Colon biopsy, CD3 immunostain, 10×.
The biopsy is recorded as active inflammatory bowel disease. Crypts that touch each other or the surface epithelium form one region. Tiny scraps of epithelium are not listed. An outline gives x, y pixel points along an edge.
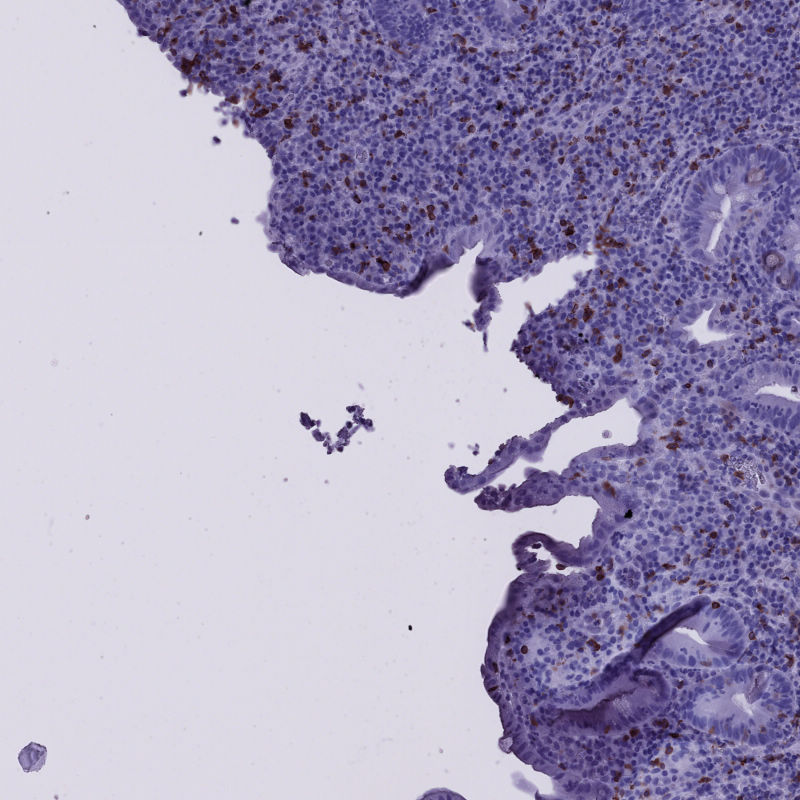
Epithelium makes up about 20% of the tissue, in 11 regions, 6 cut by the border.
Epithelium:
(374, 19) (387, 38) (421, 47) (430, 44) (444, 15) (446, 0) (372, 0)
(463, 0) (475, 18) (495, 37) (514, 35) (537, 12) (536, 0)
(630, 22) (654, 33) (680, 27) (687, 22) (695, 0) (634, 0)
(490, 219) (474, 220) (459, 230) (439, 252) (429, 257) (422, 267) (423, 276) (431, 278) (451, 268) (467, 252) (479, 249) (470, 288) (479, 305) (474, 317) (481, 329) (485, 328) (487, 314) (500, 303) (497, 286) (505, 278) (504, 227) (499, 222)
(736, 148) (692, 182) (678, 219) (690, 255) (712, 264) (728, 254) (741, 226) (765, 210) (755, 244) (761, 267) (778, 287) (799, 293) (799, 175) (771, 148)
(745, 331) (721, 315) (720, 299) (707, 297) (686, 304) (667, 327) (667, 340) (679, 353) (721, 358) (740, 346); excluding (710, 310) (711, 314) (708, 319) (707, 327) (709, 330) (713, 332) (724, 333) (728, 337) (724, 340) (713, 341) (708, 344) (701, 344) (693, 337) (692, 333) (688, 330) (688, 327) (692, 325) (704, 311)
(725, 383) (722, 397) (730, 410) (776, 429) (799, 434) (798, 366) (757, 363)
(629, 387) (614, 389) (528, 438) (511, 438) (478, 473) (470, 472) (465, 466) (451, 465) (444, 474) (448, 487) (462, 495) (479, 490) (474, 501) (482, 510) (513, 513) (551, 506) (569, 496) (589, 498) (598, 506) (590, 534) (575, 546) (535, 531) (516, 540) (512, 553) (522, 574) (509, 584) (488, 629) (488, 645) (480, 671) (486, 691) (499, 708) (503, 735) (496, 745) (504, 754) (511, 753) (552, 781) (555, 795) (535, 792) (534, 799) (610, 799) (600, 783) (585, 782) (543, 758) (528, 741) (498, 685) (497, 656) (504, 632) (535, 581) (547, 570) (547, 561) (541, 553) (546, 552) (564, 567) (589, 566) (607, 550) (612, 535) (640, 510) (641, 501) (634, 492) (609, 482) (593, 482) (585, 476) (594, 464) (636, 460) (650, 455) (656, 447) (658, 409) (645, 395); excluding (640, 418) (637, 438) (631, 444) (617, 443) (593, 448) (573, 458) (560, 473) (528, 467) (524, 470) (525, 479) (521, 484) (508, 487) (493, 485) (518, 460) (539, 461) (552, 435) (574, 418) (593, 416) (621, 399) (626, 399)
(746, 633) (733, 612) (698, 598) (652, 627) (636, 647) (684, 667) (722, 668) (741, 655)
(669, 687) (656, 671) (630, 663) (609, 664) (590, 683) (547, 697) (531, 717) (538, 728) (554, 736) (614, 736) (662, 712) (669, 702)
(684, 692) (681, 713) (693, 726) (749, 746) (780, 739) (794, 707) (791, 684) (766, 665) (723, 670)